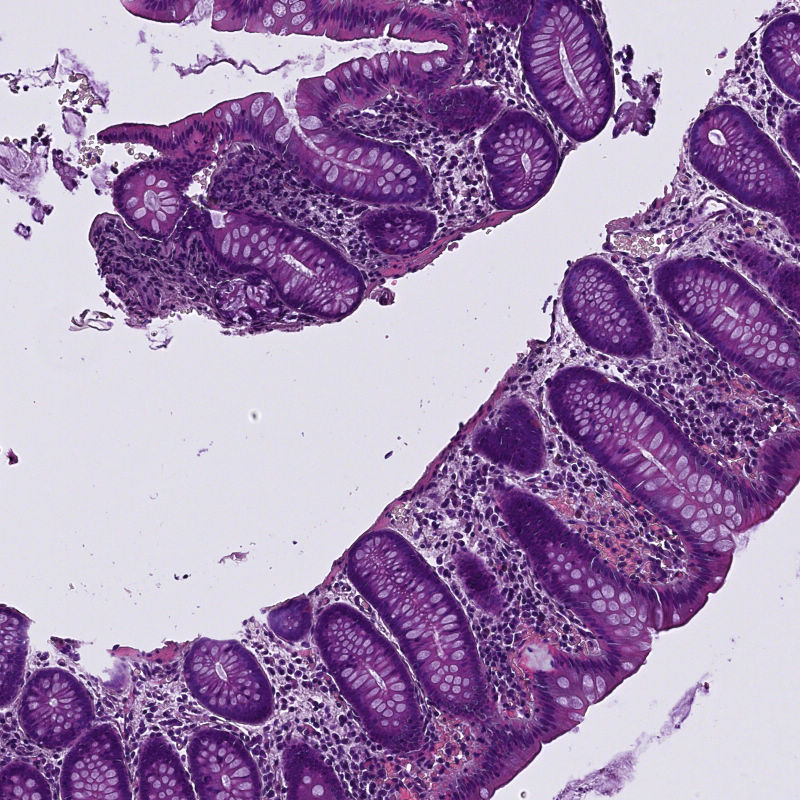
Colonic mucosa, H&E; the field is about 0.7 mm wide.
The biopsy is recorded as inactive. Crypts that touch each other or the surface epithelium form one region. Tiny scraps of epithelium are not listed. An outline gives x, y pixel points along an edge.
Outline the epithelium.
(99, 138) (109, 145) (141, 144) (162, 154) (119, 176) (114, 205) (142, 236) (204, 242) (230, 274) (214, 293) (226, 319) (244, 324) (298, 310) (335, 323) (365, 298) (360, 271) (338, 249) (300, 227) (236, 205) (196, 205) (187, 193) (194, 175) (217, 149) (253, 143) (327, 193) (393, 205) (370, 214) (364, 227) (383, 253) (407, 259) (424, 250) (435, 233) (434, 216) (409, 207) (429, 195) (429, 174) (399, 146) (354, 133) (338, 123) (335, 114) (341, 107) (365, 107) (391, 91) (403, 91) (414, 97) (428, 120) (467, 132) (487, 125) (502, 106) (490, 91) (452, 88) (469, 41) (466, 21) (452, 11) (387, 0) (125, 0) (132, 14) (160, 23) (181, 22) (210, 0) (211, 23) (221, 32) (325, 36) (341, 42) (388, 37) (446, 48) (383, 51) (303, 80) (296, 95) (296, 124) (276, 98) (257, 92) (167, 125) (117, 124) (101, 131)
(477, 0) (477, 9) (488, 19) (512, 25) (527, 20) (518, 48) (523, 75) (543, 109) (570, 138) (581, 143) (593, 139) (610, 119) (615, 123) (614, 138) (628, 127) (644, 137) (656, 121) (661, 74) (653, 71) (639, 81) (625, 73) (621, 79) (631, 99) (617, 107) (607, 49) (595, 23) (575, 0)
(508, 110) (487, 131) (480, 150) (498, 207) (523, 213) (550, 190) (562, 162) (541, 122) (526, 112)
(706, 110) (689, 131) (694, 168) (743, 204) (775, 215) (799, 238) (799, 181) (772, 141) (736, 105)
(787, 14) (764, 32) (761, 58) (774, 83) (799, 102) (799, 15)
(797, 115) (784, 125) (783, 135) (787, 149) (799, 165) (799, 115)
(55, 149) (52, 152) (52, 165) (60, 177) (63, 187) (70, 192) (74, 191) (85, 174) (80, 167) (74, 167) (65, 161) (62, 150)
(733, 244) (731, 254) (799, 316) (799, 268) (751, 241)
(722, 263) (668, 261) (655, 272) (656, 291) (730, 364) (783, 397) (796, 417) (763, 447) (750, 480) (719, 465) (636, 390) (583, 366) (553, 378) (548, 400) (564, 431) (681, 539) (687, 561) (674, 582) (646, 584) (607, 563) (542, 499) (503, 487) (498, 501) (510, 539) (527, 553) (547, 592) (599, 643) (591, 654) (547, 650) (532, 671) (531, 713) (519, 718) (499, 711) (460, 604) (407, 540) (374, 526) (345, 555) (350, 581) (397, 638) (428, 697) (478, 735) (474, 761) (445, 778) (429, 799) (491, 799) (544, 745) (576, 727) (590, 706) (637, 673) (654, 634) (682, 627) (726, 581) (737, 538) (767, 521) (799, 483) (799, 336)
(578, 260) (565, 275) (562, 304) (580, 338) (616, 357) (649, 356) (655, 334) (626, 281) (602, 259)
(514, 400) (501, 410) (497, 419) (476, 433) (473, 447) (495, 463) (530, 475) (545, 463) (545, 440) (530, 407)
(0, 604) (0, 706) (6, 706) (17, 695) (24, 678) (29, 622) (19, 611)
(197, 639) (183, 664) (192, 695) (205, 708) (228, 720) (244, 724) (265, 722) (273, 711) (274, 693) (253, 654) (234, 640)
(303, 597) (289, 599) (278, 605) (269, 615) (269, 625) (277, 636) (285, 641) (299, 641) (308, 634) (313, 619) (313, 609) (309, 601)
(330, 606) (318, 619) (315, 641) (341, 693) (378, 744) (400, 755) (417, 751) (424, 720) (407, 667) (362, 614) (343, 603)
(460, 553) (455, 562) (456, 572) (467, 594) (481, 609) (489, 613) (498, 612) (505, 600) (495, 579) (474, 554)
(0, 772) (0, 799) (52, 799) (46, 780) (27, 764) (16, 762)
(39, 670) (19, 703) (27, 736) (49, 750) (80, 739) (65, 759) (62, 799) (133, 799) (120, 737) (108, 725) (88, 729) (94, 706) (83, 684) (57, 667)
(262, 780) (243, 743) (212, 728) (198, 732) (187, 751) (196, 792) (166, 740) (150, 738) (139, 754) (139, 799) (262, 799)
(285, 749) (282, 762) (287, 799) (350, 799) (317, 750) (300, 741)
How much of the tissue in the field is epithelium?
About 55%.